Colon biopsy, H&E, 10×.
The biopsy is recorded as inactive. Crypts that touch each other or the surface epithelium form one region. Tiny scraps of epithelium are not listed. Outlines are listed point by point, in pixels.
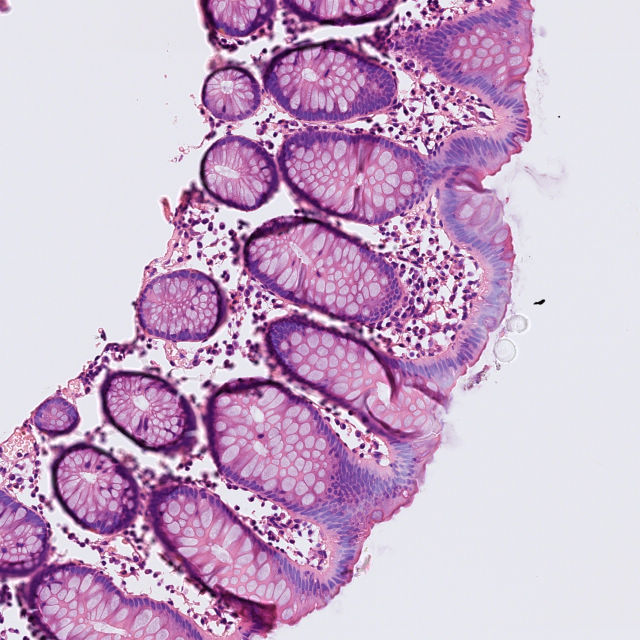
Epithelium:
(531, 0) (498, 0) (403, 40) (438, 79) (490, 107) (497, 121) (489, 130) (456, 135) (437, 154) (425, 155) (377, 134) (307, 129) (287, 138) (276, 159) (258, 142) (227, 134) (200, 162) (203, 191) (228, 208) (260, 208) (282, 178) (317, 211) (371, 227) (409, 211) (442, 182) (438, 205) (445, 231) (482, 268) (467, 322) (435, 356) (389, 355) (352, 332) (299, 314) (274, 320) (265, 333) (274, 365) (379, 437) (388, 449) (386, 466) (353, 452) (310, 400) (270, 378) (240, 378) (207, 399) (203, 420) (219, 473) (315, 525) (326, 542) (327, 565) (293, 560) (206, 489) (179, 483) (154, 491) (147, 519) (166, 554) (238, 620) (232, 633) (209, 635) (171, 604) (127, 593) (97, 568) (77, 561) (48, 565) (47, 522) (0, 489) (0, 578) (31, 578) (22, 596) (31, 623) (46, 638) (265, 639) (279, 625) (324, 608) (352, 580) (374, 526) (411, 505) (437, 447) (424, 425) (450, 402) (457, 379) (480, 359) (511, 301) (511, 229) (482, 181) (532, 135) (524, 79) (534, 46)
(200, 0) (206, 24) (234, 39) (247, 37) (270, 23) (278, 9) (276, 0)
(228, 59) (211, 66) (204, 81) (201, 100) (204, 107) (217, 119) (227, 124) (238, 124) (257, 113) (263, 101) (263, 93) (250, 69)
(262, 67) (263, 84) (274, 100) (310, 123) (344, 123) (376, 114) (398, 91) (388, 68) (342, 40) (297, 43)
(281, 0) (284, 7) (299, 19) (326, 27) (359, 26) (377, 22) (390, 15) (399, 1)
(242, 241) (244, 266) (267, 290) (335, 321) (373, 326) (405, 291) (380, 253) (322, 219) (272, 219)
(107, 375) (99, 397) (101, 411) (111, 426) (142, 451) (167, 457) (192, 451) (197, 418) (190, 402) (171, 382) (149, 370) (117, 370)
(141, 289) (135, 303) (137, 321) (150, 336) (174, 344) (201, 343) (227, 320) (229, 304) (223, 289) (202, 271) (165, 273)
(61, 396) (49, 397) (33, 412) (32, 423) (36, 429) (53, 439) (73, 433) (81, 420) (77, 409)
(59, 446) (50, 465) (52, 494) (64, 512) (80, 527) (104, 536) (128, 528) (138, 518) (142, 504) (132, 470) (113, 453) (88, 441)
Epithelium makes up about 65% of the tissue, in 10 regions, 3 cut by the border.